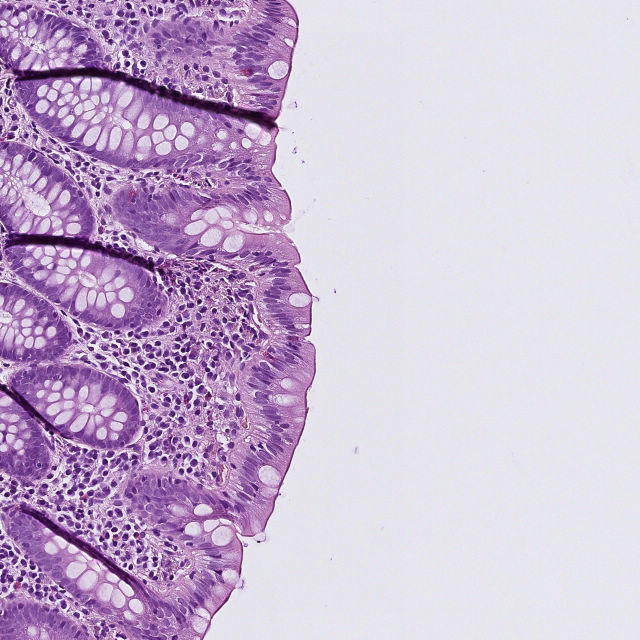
Colonic mucosa, H&E; the field is about 0.6 mm wide.
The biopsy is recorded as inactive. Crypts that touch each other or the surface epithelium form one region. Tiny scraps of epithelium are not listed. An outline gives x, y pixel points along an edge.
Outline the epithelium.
288,0 252,0 246,19 232,29 187,18 164,22 148,38 162,59 218,49 237,76 240,105 112,70 82,25 40,7 0,5 0,59 14,76 19,102 47,133 126,170 203,167 226,180 224,188 203,193 127,187 111,204 126,229 165,252 245,261 257,275 258,310 270,333 266,350 241,373 253,420 226,488 206,490 162,469 143,471 125,485 141,518 201,559 168,592 150,590 42,511 21,505 8,515 6,529 82,605 132,639 204,639 207,608 222,607 236,588 241,538 265,528 306,423 316,350 307,339 314,299 299,253 282,232 292,203 273,172 276,120 299,32
0,142 0,220 11,270 83,323 112,331 157,324 167,312 163,294 136,257 95,240 95,214 82,191 33,148
0,282 0,357 31,365 7,383 0,380 0,469 22,479 47,473 51,455 42,424 95,448 117,450 130,443 141,427 131,391 96,369 56,364 72,341 69,324 30,291
0,609 0,639 93,639 58,611 18,595
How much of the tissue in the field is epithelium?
About 65%.